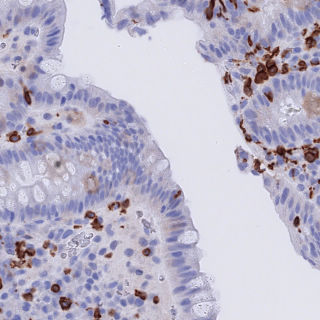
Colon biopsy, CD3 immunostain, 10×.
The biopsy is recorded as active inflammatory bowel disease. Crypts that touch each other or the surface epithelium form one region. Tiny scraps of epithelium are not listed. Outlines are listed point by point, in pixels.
Epithelium makes up about 60% of the tissue, in 4 regions, 4 cut by the border.
Epithelium:
0,0 0,36 26,26 39,33 28,67 0,72 0,136 32,109 59,109 81,128 0,149 0,225 61,222 129,197 157,220 179,319 217,319 215,291 200,269 200,233 146,119 128,101 54,67 63,63 65,0
98,0 101,17 120,28 154,25 180,11 203,33 197,51 210,64 261,54 319,20 319,0 153,0 120,10 115,0
319,73 289,72 258,88 243,113 246,141 284,148 319,137
267,175 262,185 270,195 279,217 289,228 296,250 309,263 319,265 319,208 299,195 289,184